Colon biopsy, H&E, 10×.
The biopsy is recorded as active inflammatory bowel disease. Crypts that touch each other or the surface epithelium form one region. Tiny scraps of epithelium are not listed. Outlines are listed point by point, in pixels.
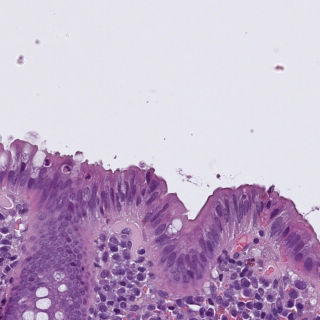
Epithelium:
0,142 0,193 22,197 30,209 23,258 0,319 89,319 93,237 115,221 142,228 159,280 178,294 204,285 219,250 244,233 271,243 290,270 319,284 318,235 292,201 271,188 219,188 190,218 150,169 106,170 27,141
Epithelium makes up about 60% of the tissue, in 1 region, 1 cut by the border.